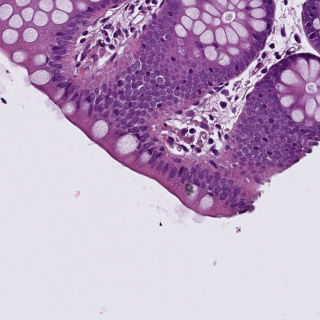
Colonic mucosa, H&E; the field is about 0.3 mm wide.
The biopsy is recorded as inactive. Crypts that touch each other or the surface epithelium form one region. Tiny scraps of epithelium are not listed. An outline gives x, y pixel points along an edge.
Epithelium makes up about 75% of the tissue, in 2 regions, 2 cut by the border.
Epithelium:
0,0 0,50 115,160 159,175 199,215 250,212 260,187 319,141 319,57 305,52 284,58 255,86 218,158 179,156 161,139 168,118 257,58 274,25 274,0 165,0 138,38 92,72 75,69 78,39 130,0
307,0 303,7 303,29 314,49 319,52 319,0